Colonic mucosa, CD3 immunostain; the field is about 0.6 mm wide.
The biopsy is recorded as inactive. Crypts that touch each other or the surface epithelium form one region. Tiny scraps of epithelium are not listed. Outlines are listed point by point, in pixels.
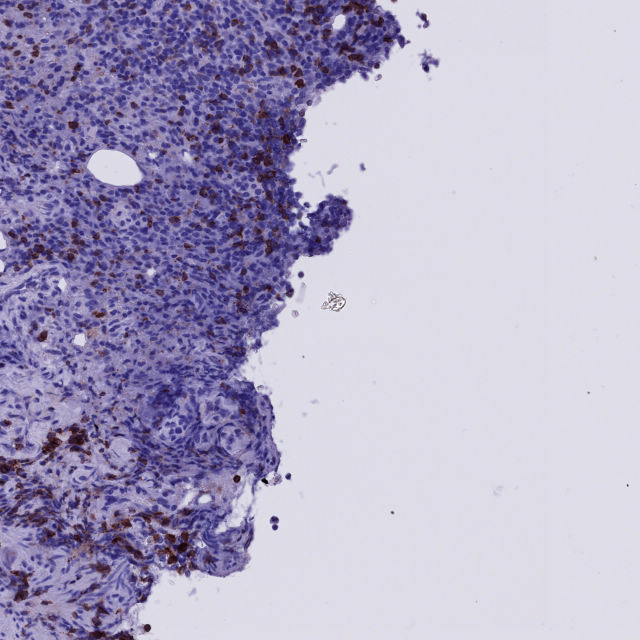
There is no epithelium in this field.